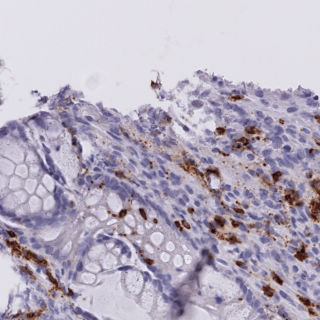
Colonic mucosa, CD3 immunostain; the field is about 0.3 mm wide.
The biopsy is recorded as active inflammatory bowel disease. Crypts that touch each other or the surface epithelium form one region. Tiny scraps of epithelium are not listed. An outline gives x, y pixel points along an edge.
Epithelium makes up about 40% of the tissue, in 1 region, 1 cut by the border.
Epithelium:
0,127 0,216 60,267 82,319 116,319 91,293 111,282 151,319 275,319 163,206 104,173 66,120 39,111